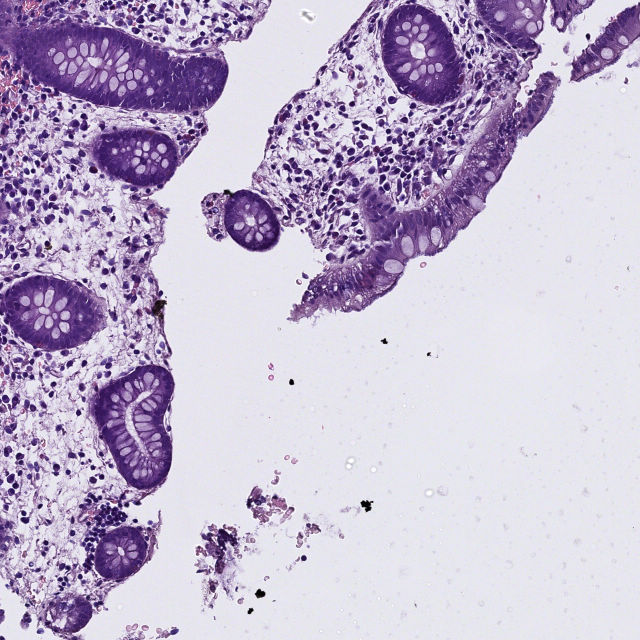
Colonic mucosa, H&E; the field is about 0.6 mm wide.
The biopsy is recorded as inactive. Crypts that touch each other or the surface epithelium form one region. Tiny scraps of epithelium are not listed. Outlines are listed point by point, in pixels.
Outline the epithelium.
0,0 0,43 61,92 105,108 179,115 211,107 230,71 219,58 172,57 117,28 73,22 16,28 13,0
556,75 550,71 541,75 523,106 510,102 497,109 449,182 420,209 399,210 383,191 372,187 363,191 362,212 371,232 369,252 320,276 304,295 305,306 314,311 350,311 371,303 391,290 410,260 433,256 481,212 518,140 549,110 559,84
397,8 381,37 388,74 400,90 420,102 438,106 453,101 462,92 465,70 448,27 421,5
475,7 495,33 511,45 528,51 537,47 536,39 544,29 547,9 550,10 551,25 564,30 596,0 475,0
639,3 618,15 573,63 572,81 580,82 614,65 639,39
96,139 93,155 101,169 113,178 142,188 167,182 179,164 173,141 145,128 121,128
233,193 223,210 227,232 236,243 252,252 272,249 280,237 280,223 274,209 249,190
5,294 2,309 7,323 23,340 47,351 67,350 87,342 105,316 102,303 93,294 52,276 25,279
159,365 142,365 113,380 91,402 91,414 119,472 142,491 166,480 173,459 165,414 175,382
86,599 70,594 52,602 45,615 49,627 58,634 72,634 83,629 93,614 93,608
135,527 118,528 108,533 98,544 95,552 95,566 104,578 121,581 132,576 143,566 147,557 148,545 142,533
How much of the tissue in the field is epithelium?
About 35%.